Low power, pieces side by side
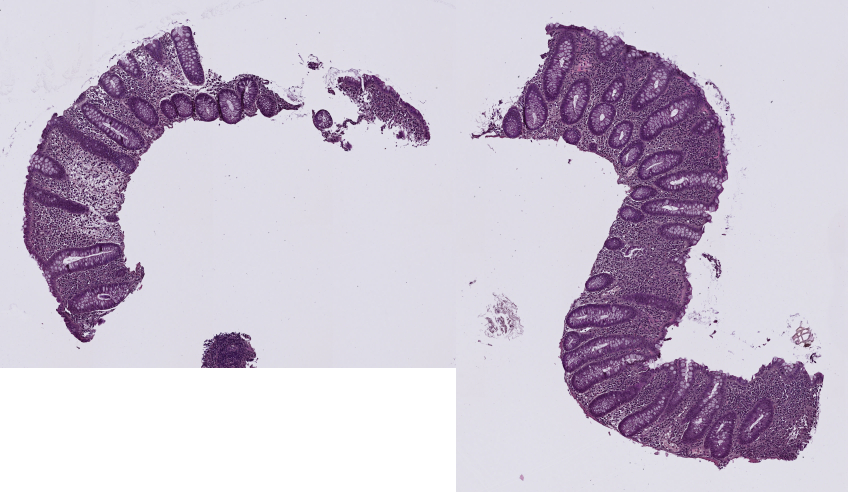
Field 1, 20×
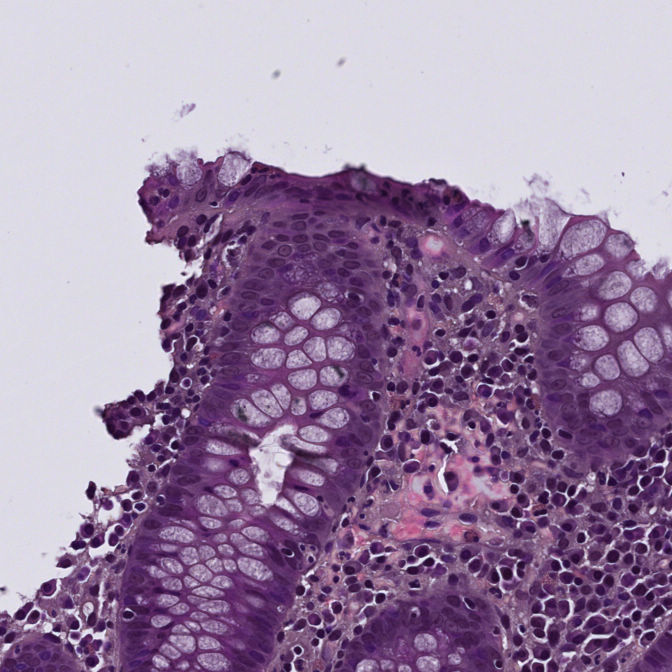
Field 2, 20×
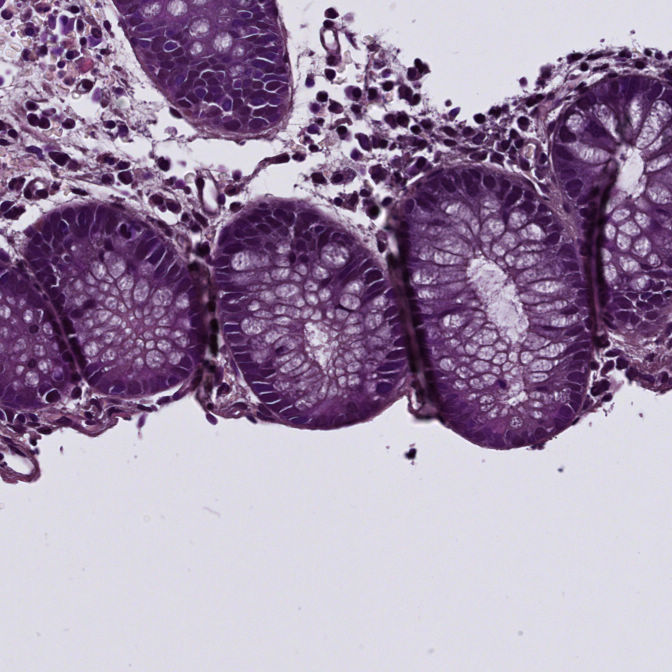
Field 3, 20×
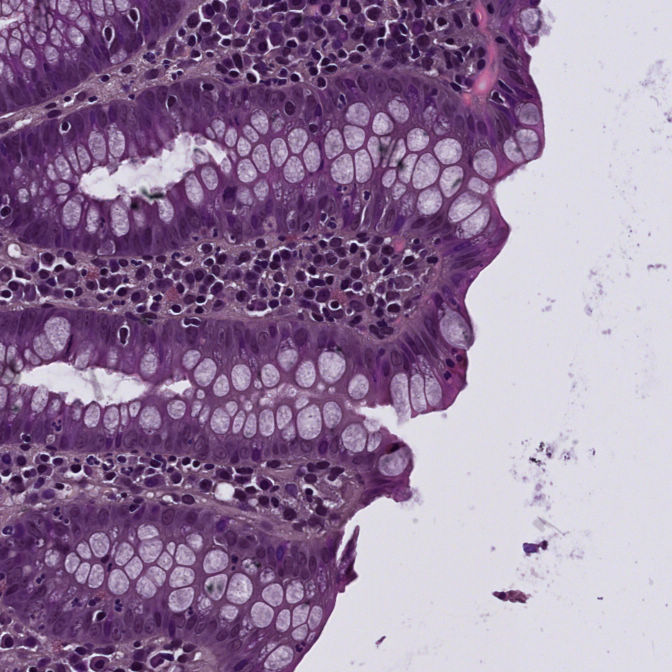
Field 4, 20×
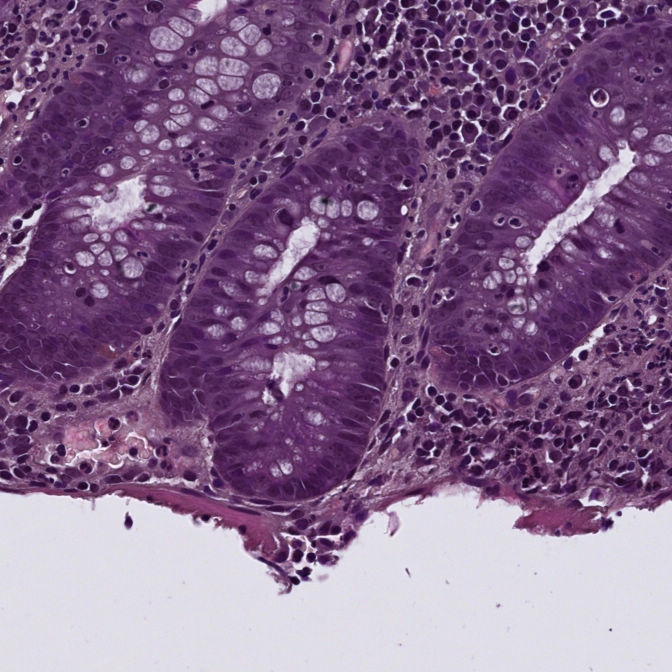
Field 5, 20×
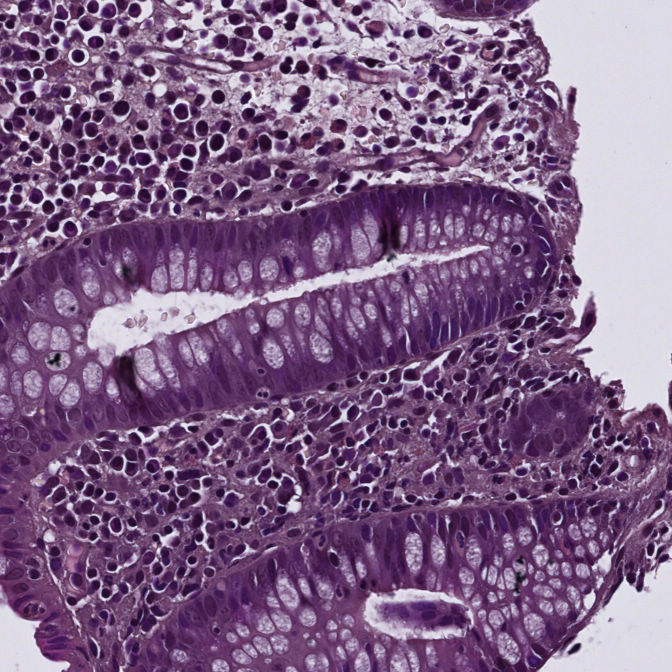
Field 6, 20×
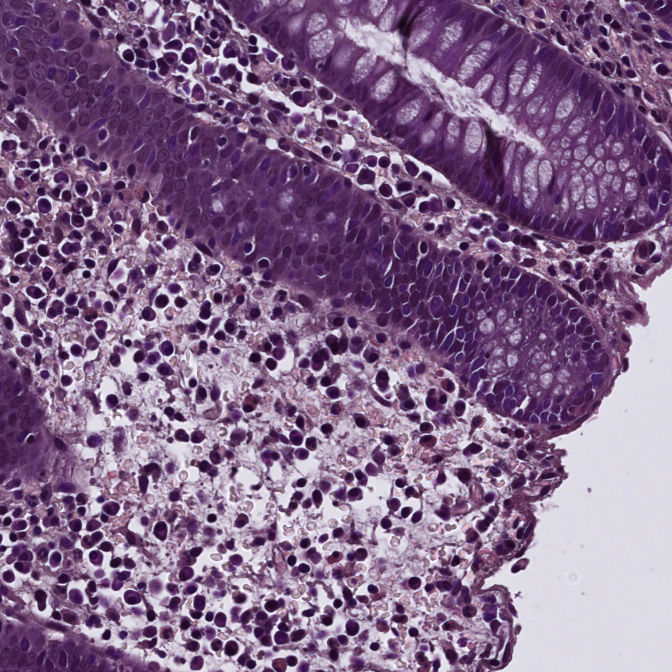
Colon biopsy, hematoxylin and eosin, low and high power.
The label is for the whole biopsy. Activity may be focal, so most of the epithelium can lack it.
Colonic mucosa with active inflammation (intraepithelial neutrophils), in inflammatory bowel disease.